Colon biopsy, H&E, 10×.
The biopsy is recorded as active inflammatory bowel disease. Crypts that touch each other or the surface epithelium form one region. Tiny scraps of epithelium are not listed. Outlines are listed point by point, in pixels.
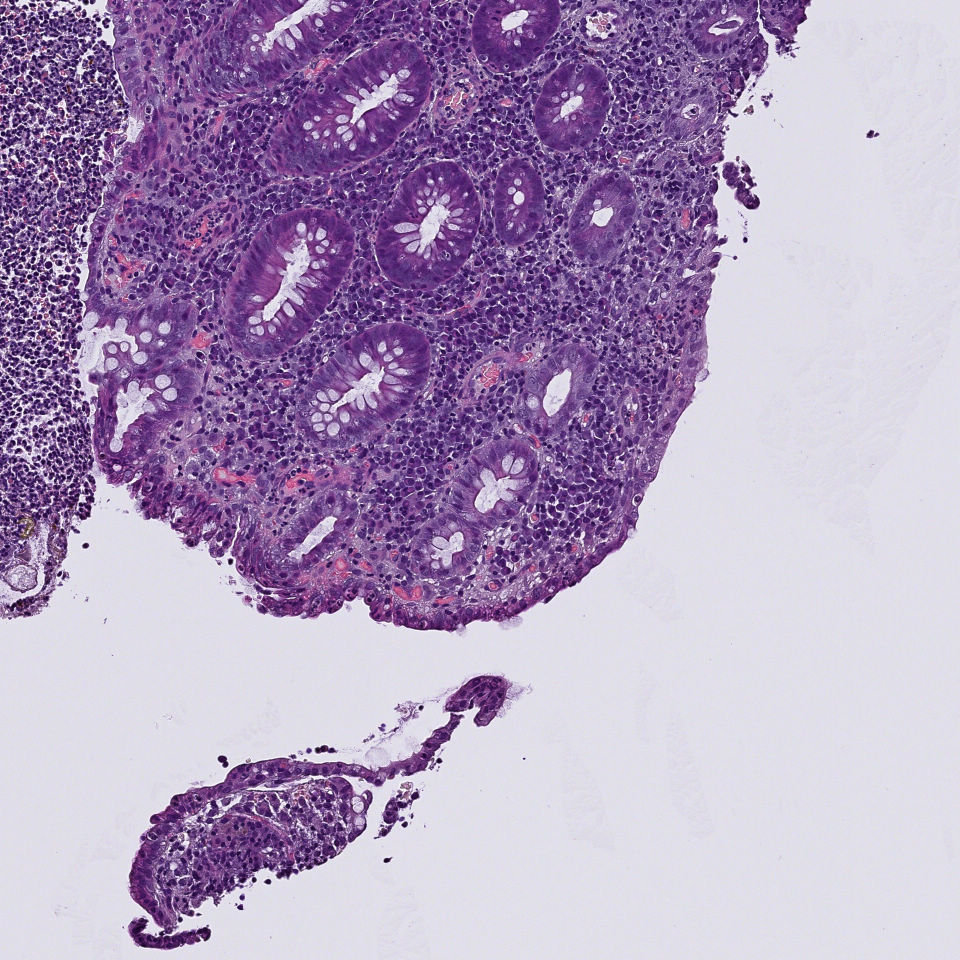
Epithelium:
(107, 0) (115, 32) (121, 37) (115, 51) (118, 74) (127, 94) (141, 109) (144, 120) (137, 139) (128, 143) (120, 154) (120, 164) (104, 195) (103, 208) (90, 229) (86, 312) (95, 317) (96, 328) (114, 331) (121, 327) (126, 336) (103, 346) (101, 367) (89, 377) (98, 393) (93, 443) (108, 482) (114, 488) (124, 486) (141, 517) (168, 524) (183, 536) (188, 547) (205, 542) (211, 557) (216, 559) (229, 552) (236, 561) (239, 575) (257, 593) (259, 612) (272, 612) (280, 618) (312, 619) (322, 613) (333, 614) (345, 603) (361, 598) (373, 619) (414, 630) (452, 632) (475, 621) (500, 623) (539, 602) (548, 603) (560, 591) (579, 583) (609, 554) (619, 550) (630, 538) (630, 532) (637, 529) (639, 507) (646, 490) (658, 475) (675, 424) (696, 393) (697, 376) (707, 354) (705, 322) (709, 296) (702, 290) (690, 303) (685, 331) (681, 335) (684, 351) (680, 367) (685, 380) (678, 399) (652, 433) (645, 458) (632, 476) (617, 533) (519, 599) (487, 607) (422, 612) (406, 608) (361, 574) (324, 591) (304, 591) (297, 584) (302, 573) (344, 541) (357, 520) (358, 508) (338, 490) (321, 493) (298, 513) (290, 530) (275, 542) (259, 526) (257, 512) (243, 502) (217, 502) (199, 489) (171, 477) (158, 442) (163, 431) (187, 411) (197, 391) (197, 375) (180, 359) (182, 349) (191, 338) (195, 316) (190, 305) (176, 299) (152, 301) (141, 306) (114, 302) (112, 288) (100, 284) (99, 261) (108, 225) (121, 198) (132, 189) (168, 138) (165, 112) (151, 99) (152, 90) (143, 82) (135, 46) (126, 37) (127, 20) (136, 10) (136, 0); excluding (143, 396) (145, 399) (140, 406) (142, 412) (125, 430) (120, 430) (118, 428) (120, 424) (117, 415) (118, 408) (127, 408) (130, 403) (136, 403) (139, 397)
(193, 81) (218, 93) (247, 92) (278, 83) (334, 41) (364, 0) (324, 0) (315, 12) (278, 32) (276, 24) (289, 20) (310, 0) (242, 0) (214, 30) (214, 40) (207, 44)
(415, 45) (382, 43) (311, 91) (271, 141) (270, 167) (313, 176) (390, 147) (419, 114) (432, 83); excluding (394, 76) (396, 81) (392, 85) (394, 90) (392, 95) (382, 100) (376, 106) (366, 110) (355, 121) (353, 121) (352, 119) (354, 116) (354, 109) (361, 107) (365, 100) (371, 99) (375, 93) (380, 91) (381, 86) (388, 82) (392, 76)
(486, 0) (472, 27) (477, 56) (502, 72) (527, 66) (559, 25) (557, 0)
(591, 65) (567, 65) (542, 89) (535, 107) (535, 128) (541, 140) (553, 149) (586, 146) (604, 123) (609, 107) (608, 83) (602, 72)
(683, 34) (696, 52) (710, 59) (744, 48) (740, 66) (746, 80) (750, 74) (761, 75) (767, 57) (757, 18) (779, 38) (778, 53) (787, 52) (810, 0) (708, 0) (687, 18)
(339, 217) (308, 208) (259, 233) (227, 300) (227, 330) (242, 355) (275, 357) (323, 313) (353, 258) (354, 236)
(452, 162) (425, 166) (407, 179) (379, 223) (377, 256) (397, 282) (440, 284) (471, 252) (482, 205) (468, 176); excluding (441, 206) (448, 212) (448, 214) (444, 218) (439, 219) (438, 231) (434, 238) (430, 242) (423, 245) (422, 244) (423, 234) (421, 231) (422, 223) (428, 217) (435, 206)
(523, 160) (509, 162) (501, 169) (494, 195) (493, 213) (497, 232) (514, 246) (534, 235) (544, 214) (541, 178)
(623, 176) (610, 173) (598, 178) (577, 204) (569, 239) (579, 258) (590, 262) (608, 259) (632, 226) (637, 199) (632, 184)
(727, 163) (722, 174) (727, 184) (736, 190) (735, 196) (737, 200) (749, 210) (757, 209) (760, 205) (760, 199) (751, 193) (751, 189) (755, 186) (751, 177) (751, 169) (747, 165) (739, 168) (733, 163)
(419, 331) (378, 326) (343, 346) (297, 406) (296, 422) (307, 439) (325, 450) (342, 448) (403, 413) (429, 374) (429, 346)
(579, 345) (563, 346) (532, 368) (513, 369) (518, 390) (515, 414) (535, 435) (547, 438) (560, 432) (594, 380) (596, 361); excluding (568, 371) (570, 373) (569, 391) (559, 408) (549, 415) (544, 407) (547, 388) (556, 376)
(529, 447) (514, 440) (500, 441) (471, 460) (453, 482) (446, 510) (423, 530) (413, 547) (412, 565) (420, 576) (437, 580) (464, 573) (478, 558) (486, 536) (518, 513) (539, 477) (537, 458)
(510, 681) (487, 675) (468, 679) (445, 707) (450, 714) (448, 723) (437, 729) (422, 745) (420, 751) (387, 766) (374, 769) (357, 763) (313, 763) (277, 758) (245, 763) (233, 769) (226, 780) (217, 785) (193, 788) (175, 796) (163, 811) (150, 817) (151, 826) (140, 837) (142, 843) (129, 876) (130, 892) (135, 902) (161, 928) (159, 933) (153, 934) (146, 930) (147, 920) (142, 918) (134, 921) (130, 933) (135, 942) (148, 949) (170, 950) (210, 938) (211, 931) (206, 927) (172, 934) (174, 923) (157, 899) (156, 869) (175, 832) (188, 818) (216, 798) (260, 786) (276, 786) (310, 777) (323, 777) (338, 797) (338, 808) (348, 830) (347, 838) (352, 842) (365, 831) (372, 795) (368, 791) (358, 793) (349, 779) (356, 778) (379, 786) (397, 775) (409, 776) (424, 770) (449, 739) (465, 711) (477, 708) (474, 721) (482, 727) (497, 717) (507, 698)
Epithelium makes up about 35% of the tissue, in 15 regions, 4 cut by the border.